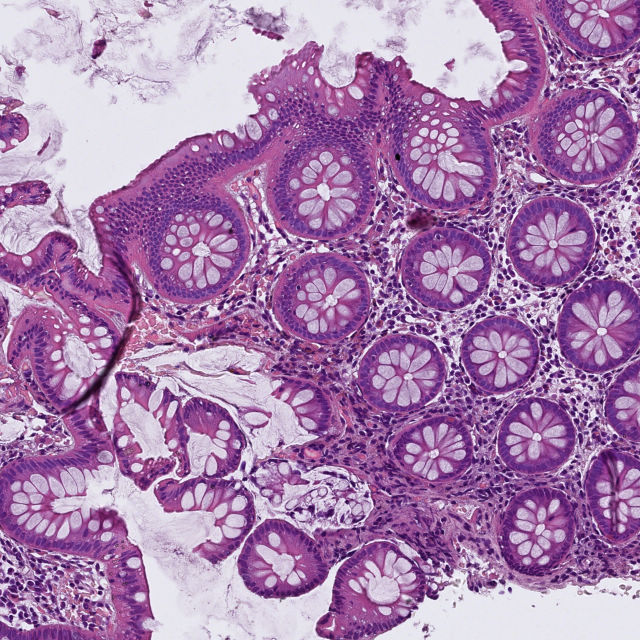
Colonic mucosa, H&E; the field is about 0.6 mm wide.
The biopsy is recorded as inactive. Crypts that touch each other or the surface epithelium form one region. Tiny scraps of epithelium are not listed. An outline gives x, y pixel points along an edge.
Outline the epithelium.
(18, 112) (0, 114) (0, 154) (14, 149) (28, 135) (30, 126) (25, 117)
(639, 0) (474, 0) (499, 34) (508, 62) (524, 64) (485, 101) (446, 96) (415, 81) (403, 58) (370, 51) (356, 58) (349, 83) (334, 85) (323, 74) (322, 49) (306, 46) (251, 87) (258, 110) (246, 123) (182, 141) (129, 185) (85, 208) (100, 254) (95, 273) (62, 231) (25, 253) (0, 240) (0, 278) (45, 294) (57, 306) (23, 308) (7, 362) (14, 368) (30, 363) (72, 436) (69, 449) (19, 458) (2, 471) (0, 527) (33, 548) (99, 562) (115, 625) (105, 633) (62, 624) (26, 630) (0, 621) (0, 639) (152, 639) (146, 567) (127, 522) (106, 508) (87, 514) (56, 509) (60, 495) (52, 482) (63, 486) (72, 471) (84, 477) (117, 464) (141, 489) (150, 488) (165, 510) (210, 514) (220, 538) (208, 538) (195, 551) (216, 566) (244, 542) (238, 571) (260, 597) (294, 598) (320, 586) (330, 567) (314, 539) (281, 519) (253, 528) (253, 497) (231, 476) (248, 439) (225, 408) (119, 372) (116, 410) (107, 425) (101, 393) (126, 344) (105, 312) (129, 321) (137, 316) (137, 269) (176, 303) (200, 304) (227, 290) (251, 249) (244, 213) (228, 186) (256, 167) (263, 168) (275, 222) (313, 240) (346, 237) (365, 224) (377, 194) (380, 150) (417, 202) (447, 212) (480, 203) (498, 182) (491, 130) (531, 111) (545, 84) (548, 64) (535, 13) (575, 50) (604, 58) (639, 38); excluding (124, 409) (130, 405) (137, 405) (158, 420) (164, 430) (164, 443) (169, 453) (167, 456) (156, 458) (143, 456) (141, 445) (135, 439) (123, 417)
(555, 97) (538, 113) (532, 147) (545, 167) (580, 185) (618, 175) (634, 155) (639, 133) (622, 103) (602, 89) (575, 89)
(49, 188) (41, 180) (23, 180) (0, 185) (0, 219) (6, 210) (15, 207) (44, 205) (50, 194)
(316, 253) (297, 260) (282, 273) (274, 289) (272, 309) (283, 328) (309, 342) (326, 345) (344, 339) (360, 326) (369, 313) (372, 296) (358, 267) (339, 255)
(422, 233) (403, 252) (401, 270) (407, 290) (423, 305) (440, 311) (459, 310) (475, 302) (493, 271) (485, 244) (456, 228)
(557, 197) (539, 198) (523, 207) (507, 240) (518, 273) (531, 284) (547, 288) (573, 280) (595, 249) (596, 234) (588, 214)
(278, 376) (273, 397) (293, 412) (298, 425) (313, 439) (324, 437) (335, 414) (324, 390) (305, 379)
(391, 335) (377, 342) (364, 356) (357, 372) (357, 385) (362, 395) (380, 410) (397, 414) (420, 411) (440, 392) (447, 375) (446, 362) (430, 340) (413, 334)
(491, 315) (466, 334) (461, 357) (483, 391) (502, 395) (531, 379) (540, 364) (540, 348) (528, 325) (511, 316)
(618, 280) (596, 280) (565, 303) (558, 319) (563, 355) (585, 372) (612, 370) (639, 347) (639, 297)
(639, 361) (617, 378) (611, 386) (605, 402) (605, 415) (613, 429) (620, 435) (638, 443)
(303, 462) (280, 454) (261, 459) (252, 468) (252, 481) (264, 497) (270, 500) (280, 498) (285, 494) (287, 486) (305, 484) (303, 473) (307, 467)
(460, 420) (433, 417) (405, 429) (392, 448) (393, 471) (418, 489) (434, 490) (458, 478) (474, 455) (472, 437)
(549, 487) (538, 487) (517, 496) (497, 527) (499, 549) (506, 564) (513, 571) (535, 579) (564, 561) (575, 540) (576, 514) (566, 497)
(531, 397) (519, 404) (502, 423) (498, 436) (499, 453) (507, 466) (529, 475) (549, 473) (570, 458) (577, 433) (562, 404)
(605, 450) (587, 473) (585, 492) (602, 533) (622, 543) (639, 532) (639, 461) (619, 450)
(435, 580) (419, 558) (397, 545) (367, 545) (339, 569) (332, 603) (316, 631) (327, 639) (374, 639) (408, 620) (432, 593)
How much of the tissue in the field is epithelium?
About 55%.